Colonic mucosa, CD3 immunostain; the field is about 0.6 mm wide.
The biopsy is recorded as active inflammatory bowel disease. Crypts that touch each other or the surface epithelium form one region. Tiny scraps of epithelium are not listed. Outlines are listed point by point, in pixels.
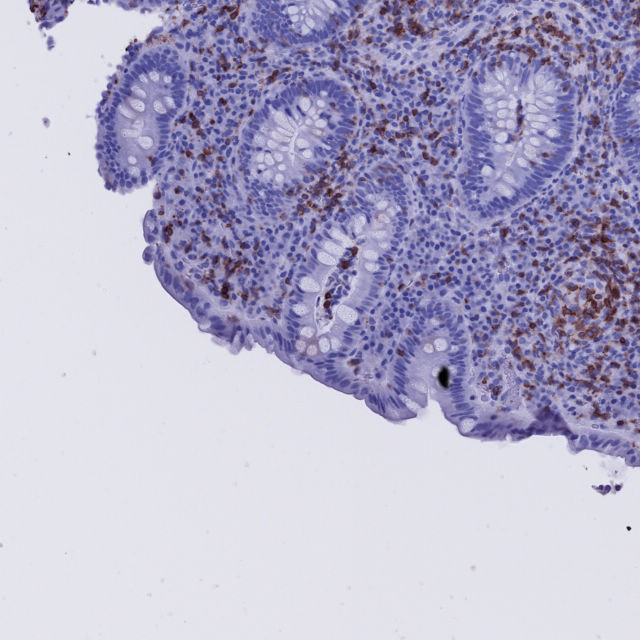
Epithelium:
(172, 47) (145, 53) (99, 117) (98, 171) (113, 191) (128, 193) (173, 169) (173, 123) (185, 102) (186, 61)
(343, 84) (306, 78) (272, 95) (242, 133) (236, 169) (255, 215) (275, 219) (347, 146) (357, 105)
(250, 28) (272, 48) (313, 45) (343, 29) (369, 0) (255, 0)
(531, 52) (494, 56) (482, 64) (464, 98) (467, 129) (459, 201) (467, 215) (483, 224) (540, 192) (575, 145) (571, 76)
(639, 60) (622, 82) (612, 113) (620, 160) (632, 173) (639, 173)
(141, 217) (143, 261) (202, 331) (235, 355) (258, 346) (393, 423) (416, 417) (433, 400) (466, 438) (490, 442) (561, 436) (575, 453) (590, 451) (639, 469) (639, 446) (612, 433) (572, 428) (547, 395) (532, 398) (519, 412) (483, 404) (471, 377) (466, 325) (448, 300) (433, 300) (417, 310) (394, 351) (384, 384) (361, 379) (349, 367) (349, 354) (384, 294) (412, 212) (410, 185) (388, 162) (357, 179) (312, 238) (280, 325) (222, 312) (174, 268) (160, 242) (157, 211) (150, 208)
Epithelium makes up about 40% of the tissue, in 6 regions, 3 cut by the border.